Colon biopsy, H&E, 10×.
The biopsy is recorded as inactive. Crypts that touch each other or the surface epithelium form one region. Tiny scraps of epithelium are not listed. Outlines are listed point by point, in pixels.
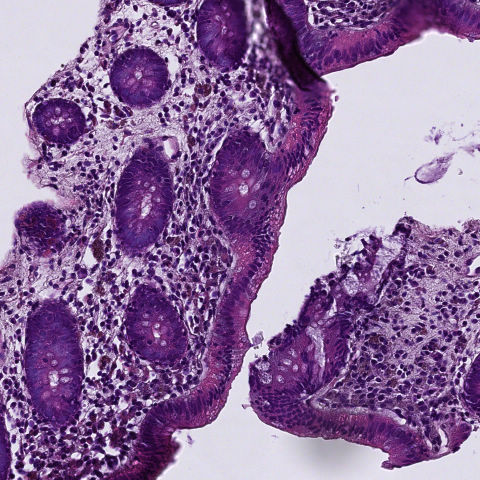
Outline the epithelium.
35,110 35,130 44,140 64,148 76,143 87,130 88,123 83,111 70,100 50,99
478,7 463,0 403,0 369,29 332,33 310,23 304,0 264,0 271,36 292,74 295,126 274,148 255,132 234,131 218,152 209,204 236,261 214,321 207,371 190,393 149,412 129,460 104,479 157,479 173,459 174,434 211,423 224,407 251,345 252,303 280,244 277,199 305,176 328,129 333,104 324,77 391,55 426,31 479,39
137,47 122,53 113,63 110,86 126,104 146,109 163,99 170,87 170,73 164,59 147,47
205,0 196,15 199,48 214,66 232,70 242,62 249,46 250,27 244,2
35,202 19,214 15,226 33,248 45,253 60,236 62,220 57,210 49,203
155,141 135,151 117,186 115,235 129,254 142,252 158,240 175,204 170,163
404,222 382,239 369,237 358,254 343,258 328,276 316,280 297,319 250,365 252,407 268,425 304,438 380,450 387,455 382,464 387,470 428,460 422,436 379,413 319,408 310,396 340,375 354,321 404,272 413,235
48,300 26,325 24,382 35,410 63,426 82,405 85,357 74,316 64,303
142,285 125,312 127,340 132,349 149,362 172,365 187,348 189,339 184,323 155,287
479,354 465,378 465,382 463,387 463,401 466,407 479,416
0,390 0,479 7,479 12,465 12,449 4,420 4,404
449,411 441,418 440,426 447,439 446,447 454,453 457,452 461,445 468,439 472,431 471,422 460,413
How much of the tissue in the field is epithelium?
About 40%.